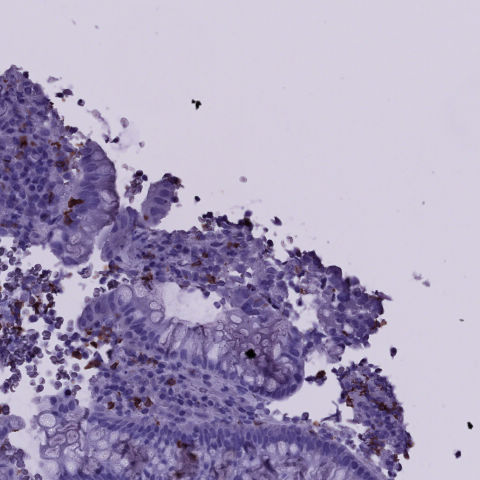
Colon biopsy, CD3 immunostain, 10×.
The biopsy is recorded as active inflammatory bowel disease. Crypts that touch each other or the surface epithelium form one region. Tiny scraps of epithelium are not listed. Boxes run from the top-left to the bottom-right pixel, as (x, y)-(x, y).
Epithelium makes up about 40% of the tissue, in 4 regions, 2 cut by the border.
Epithelium:
(49, 140)-(183, 269)
(77, 278)-(306, 402)
(0, 414)-(27, 479)
(29, 394)-(383, 479)